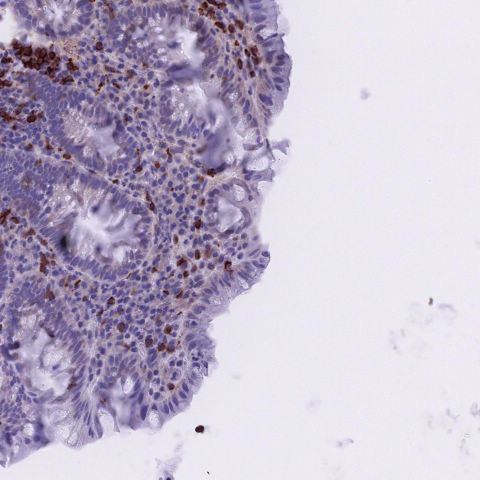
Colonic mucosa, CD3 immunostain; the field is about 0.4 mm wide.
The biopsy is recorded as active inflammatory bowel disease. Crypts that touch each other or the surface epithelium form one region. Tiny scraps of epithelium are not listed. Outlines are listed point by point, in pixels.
Epithelium:
278,0 243,2 263,57 255,100 209,25 187,7 133,5 107,19 105,35 119,54 161,72 157,112 162,128 192,140 208,172 231,175 207,192 204,217 208,231 235,240 243,258 207,276 182,325 187,356 183,376 168,393 155,398 147,391 147,363 124,351 105,360 92,390 86,341 61,294 47,277 27,273 6,306 0,348 0,466 58,441 73,449 104,435 104,415 112,418 116,432 150,428 151,415 162,427 185,411 216,361 216,346 208,333 212,321 260,280 270,260 255,224 263,201 259,185 276,174 268,133 289,93 292,74 285,34 279,29; excluding 179,30 187,29 197,34 197,38 192,48 192,51 196,58 194,61 184,59 178,54 178,52 181,50 181,44 177,38 177,33
10,0 19,25 51,41 78,37 94,15 93,0
27,78 28,94 43,106 49,132 78,163 115,176 140,155 134,136 99,98 83,89 57,85 42,75
0,151 0,194 64,262 106,281 143,262 152,218 139,201 76,166; excluding 125,212 124,216 118,224 114,226 110,225 106,228 106,232 112,236 112,240 109,243 105,244 97,239 95,233 82,224 83,220 94,218 96,216 103,222 106,222 111,216 116,217 121,211
Epithelium makes up about 60% of the tissue, in 4 regions, 3 cut by the border.